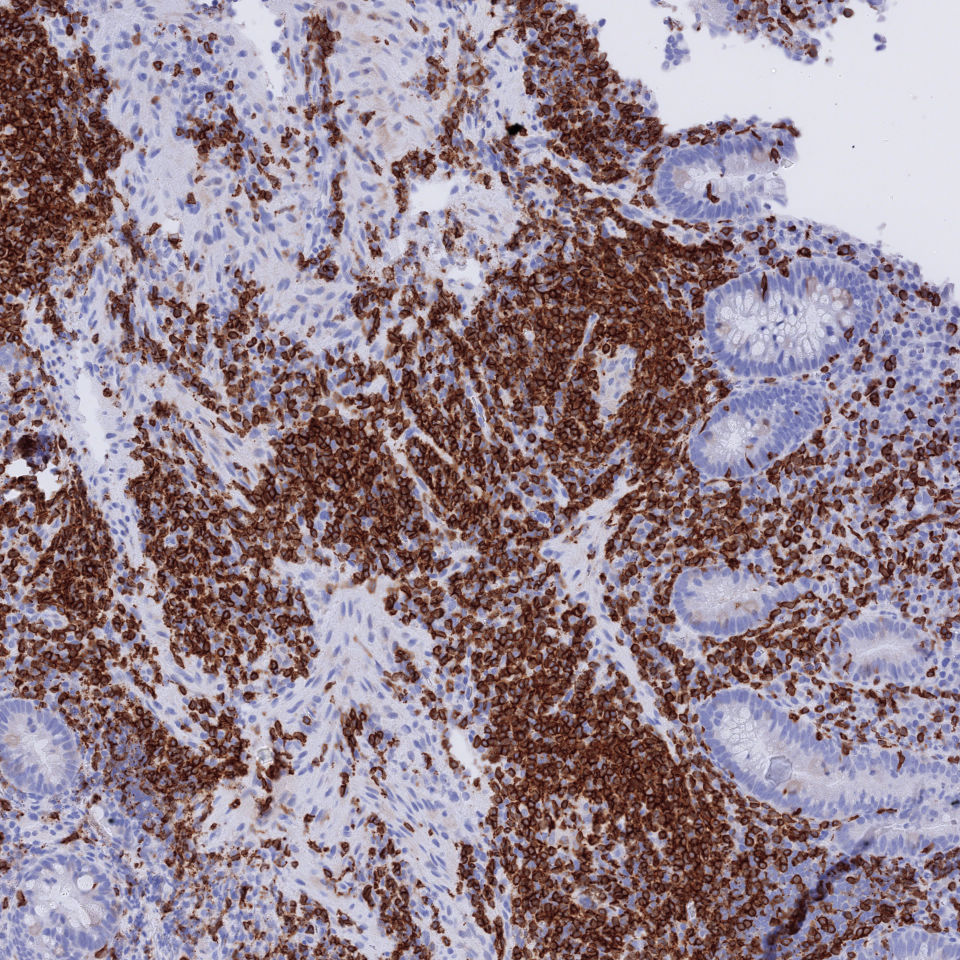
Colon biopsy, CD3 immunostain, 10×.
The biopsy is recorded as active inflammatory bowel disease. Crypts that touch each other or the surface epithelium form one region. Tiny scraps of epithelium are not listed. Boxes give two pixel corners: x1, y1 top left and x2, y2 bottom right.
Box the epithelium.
x1=702 y1=0 x2=739 y2=36
x1=654 y1=128 x2=798 y2=224
x1=704 y1=260 x2=880 y2=377
x1=690 y1=386 x2=830 y2=481
x1=673 y1=563 x2=819 y2=637
x1=823 y1=616 x2=935 y2=683
x1=0 y1=699 x2=81 y2=796
x1=698 y1=687 x2=959 y2=858
x1=11 y1=854 x2=121 y2=959
x1=855 y1=929 x2=959 y2=959
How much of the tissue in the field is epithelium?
About 10%.